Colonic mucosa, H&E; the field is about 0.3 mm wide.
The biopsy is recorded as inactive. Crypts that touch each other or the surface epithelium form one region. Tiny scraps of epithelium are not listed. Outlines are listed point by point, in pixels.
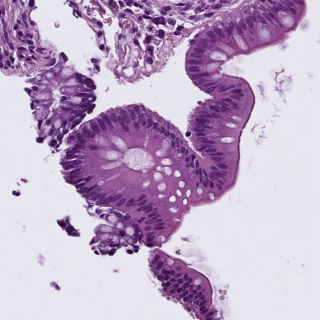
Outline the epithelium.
(306, 0) (245, 0) (190, 43) (185, 68) (207, 95) (190, 121) (195, 152) (172, 123) (141, 104) (117, 106) (85, 122) (96, 106) (96, 84) (64, 56) (32, 80) (36, 140) (48, 140) (54, 153) (67, 144) (64, 177) (89, 216) (101, 221) (92, 251) (111, 257) (121, 248) (132, 255) (145, 246) (163, 294) (197, 319) (223, 319) (211, 283) (162, 247) (193, 208) (216, 202) (237, 179) (239, 144) (256, 99) (226, 64) (282, 42) (304, 17)
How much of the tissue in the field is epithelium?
About 60%.